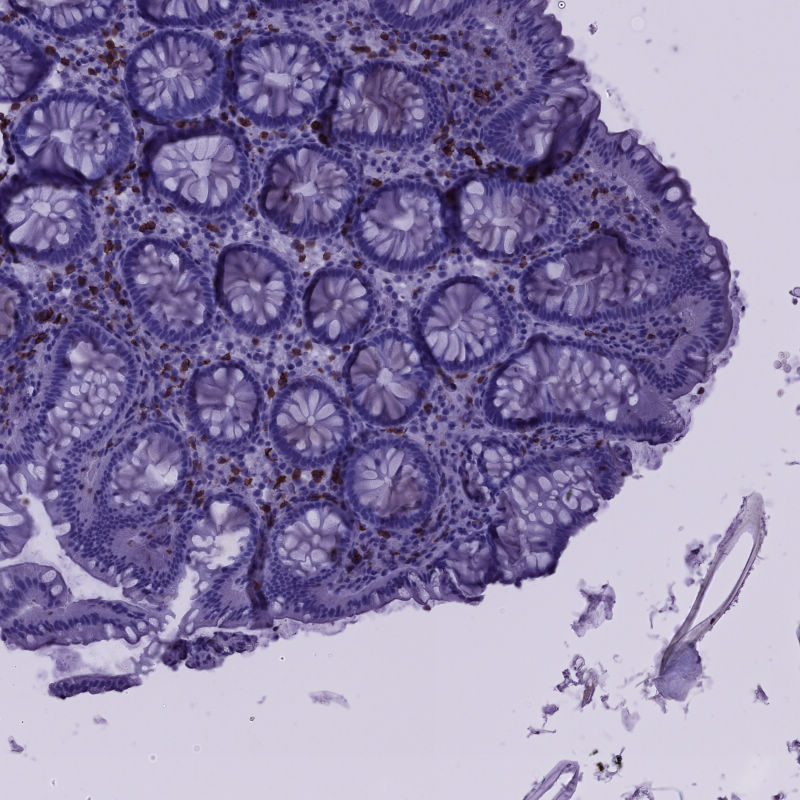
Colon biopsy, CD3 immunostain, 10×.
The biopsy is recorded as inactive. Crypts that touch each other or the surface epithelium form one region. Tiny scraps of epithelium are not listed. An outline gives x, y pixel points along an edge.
Epithelium makes up about 65% of the tissue, in 16 regions, 8 cut by the border.
Epithelium:
(84, 91) (56, 91) (22, 115) (11, 135) (20, 170) (0, 191) (0, 244) (50, 267) (93, 245) (87, 189) (120, 170) (134, 143) (120, 108)
(0, 24) (0, 103) (19, 103) (42, 85) (52, 62) (43, 48) (24, 33)
(7, 0) (13, 10) (38, 28) (70, 39) (90, 36) (106, 25) (122, 1)
(125, 66) (133, 111) (160, 127) (144, 146) (144, 173) (157, 194) (205, 217) (233, 213) (251, 188) (236, 129) (196, 120) (222, 93) (259, 127) (298, 127) (319, 112) (333, 137) (388, 152) (432, 145) (448, 106) (438, 82) (400, 61) (336, 73) (304, 34) (248, 39) (227, 57) (204, 35) (169, 30) (138, 46)
(142, 16) (154, 25) (209, 27) (230, 18) (242, 0) (136, 0)
(258, 0) (272, 10) (301, 9) (319, 5) (327, 0)
(369, 0) (383, 22) (403, 32) (470, 21) (503, 38) (526, 64) (526, 89) (482, 128) (485, 150) (536, 171) (583, 156) (622, 180) (664, 226) (659, 239) (611, 230) (533, 261) (518, 294) (534, 319) (569, 329) (680, 314) (686, 329) (671, 355) (654, 359) (592, 340) (534, 334) (491, 374) (482, 406) (488, 422) (509, 433) (587, 428) (651, 446) (683, 437) (689, 422) (681, 401) (708, 380) (735, 330) (727, 249) (696, 210) (689, 182) (637, 132) (608, 126) (586, 63) (574, 55) (575, 43) (549, 0)
(122, 261) (135, 315) (164, 344) (191, 343) (204, 336) (215, 316) (215, 300) (235, 329) (248, 337) (268, 337) (289, 322) (293, 273) (280, 254) (265, 246) (228, 246) (215, 264) (212, 279) (175, 239) (142, 239)
(257, 197) (265, 220) (302, 241) (347, 223) (360, 253) (395, 275) (424, 271) (460, 245) (483, 261) (522, 259) (557, 243) (582, 212) (577, 188) (557, 178) (463, 176) (444, 190) (401, 177) (362, 199) (355, 164) (314, 141) (279, 149)
(0, 627) (26, 651) (113, 640) (134, 649) (166, 622) (189, 570) (198, 575) (180, 623) (189, 637) (205, 628) (268, 629) (284, 619) (333, 624) (396, 601) (429, 606) (461, 600) (496, 582) (553, 573) (600, 499) (619, 493) (632, 453) (594, 442) (525, 456) (502, 438) (476, 437) (458, 470) (474, 505) (498, 512) (487, 531) (457, 539) (429, 568) (405, 570) (355, 595) (336, 593) (331, 586) (356, 520) (332, 500) (294, 508) (267, 539) (245, 497) (213, 493) (166, 547) (136, 540) (184, 492) (192, 477) (190, 449) (177, 429) (151, 423) (131, 434) (88, 481) (91, 458) (134, 398) (139, 365) (123, 343) (78, 323) (55, 350) (35, 412) (0, 450) (0, 563) (19, 555) (35, 533) (22, 499) (29, 494) (53, 528) (69, 526) (56, 536) (66, 554) (95, 580) (119, 588) (122, 597) (75, 599) (53, 565) (0, 567)
(0, 272) (0, 356) (16, 351) (29, 338) (31, 311) (30, 297) (24, 285) (15, 278)
(240, 360) (223, 360) (196, 371) (184, 392) (189, 428) (217, 453) (247, 447) (259, 431) (264, 392) (251, 368)
(276, 395) (268, 428) (290, 464) (333, 469) (354, 509) (373, 526) (405, 530) (432, 517) (441, 499) (439, 480) (421, 447) (396, 436) (354, 445) (340, 396) (311, 376) (294, 380)
(351, 268) (318, 271) (304, 292) (305, 325) (318, 342) (327, 346) (352, 341) (368, 328) (375, 314) (378, 294) (374, 284)
(489, 286) (456, 275) (432, 291) (410, 333) (386, 330) (354, 348) (342, 375) (363, 419) (379, 426) (406, 423) (427, 399) (436, 367) (469, 373) (505, 350) (513, 321)
(142, 680) (139, 677) (134, 678) (130, 674) (113, 674) (104, 672) (100, 674) (82, 675) (61, 680) (54, 683) (49, 688) (52, 694) (64, 700) (86, 692) (91, 694) (97, 694) (104, 691) (123, 692) (141, 686)